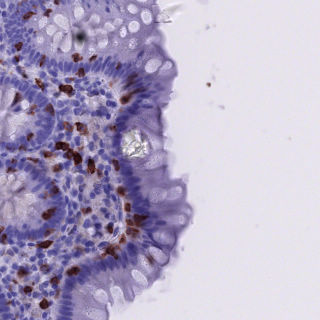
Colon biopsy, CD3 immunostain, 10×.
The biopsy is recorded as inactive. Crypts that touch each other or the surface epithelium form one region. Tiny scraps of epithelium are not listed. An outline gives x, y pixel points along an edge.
Epithelium:
(0, 71) (0, 149) (27, 151) (41, 147) (55, 124) (52, 102) (29, 81)
(14, 0) (4, 36) (15, 54) (53, 74) (104, 78) (121, 96) (109, 137) (129, 208) (127, 238) (68, 272) (55, 317) (110, 319) (114, 306) (132, 302) (174, 263) (194, 216) (165, 149) (164, 112) (178, 68) (165, 47) (158, 0)
(0, 158) (0, 242) (37, 241) (53, 235) (67, 206) (60, 188) (36, 165) (20, 158)
Epithelium makes up about 65% of the tissue, in 3 regions, 3 cut by the border.